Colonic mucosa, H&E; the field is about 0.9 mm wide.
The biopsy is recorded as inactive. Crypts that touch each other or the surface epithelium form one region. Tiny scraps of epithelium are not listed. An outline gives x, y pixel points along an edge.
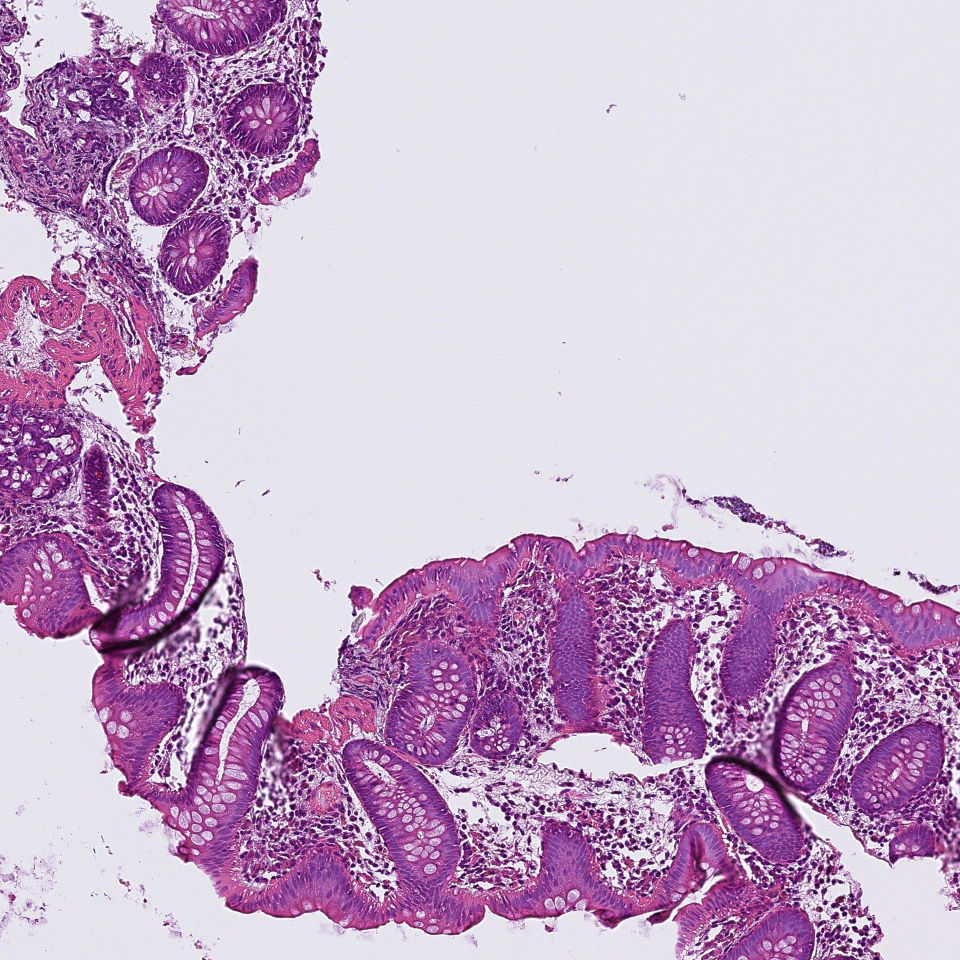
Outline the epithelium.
150,54 137,68 138,83 163,103 176,101 187,91 188,70 177,59 157,53
158,6 174,35 217,57 253,46 287,10 285,0 163,0
274,83 244,89 222,115 227,139 262,158 285,151 299,128 300,110 294,97
195,151 172,145 156,151 137,167 128,182 128,198 142,220 155,227 169,224 205,189 210,170
212,214 199,213 182,220 162,244 159,266 169,284 187,295 205,289 219,274 229,253 229,228
315,139 307,142 304,149 291,163 274,172 259,184 253,195 257,202 270,206 301,189 305,176 313,171 321,158 319,144
255,259 250,258 239,267 226,290 203,315 199,326 205,333 225,325 243,313 257,291 259,266
0,559 0,603 14,607 26,630 57,640 88,631 88,640 103,661 92,676 92,701 113,763 124,777 122,791 161,814 164,824 181,836 179,857 198,866 227,906 241,914 295,918 318,911 359,931 393,922 435,936 464,932 480,923 487,911 516,922 557,918 582,907 610,927 646,913 658,924 670,918 678,927 675,946 683,951 711,920 737,908 747,895 748,883 727,844 708,823 694,823 685,830 672,865 647,900 632,898 609,882 585,837 555,819 542,833 538,873 524,888 475,895 455,886 461,855 458,827 443,797 415,763 445,763 470,719 475,752 493,761 504,759 518,747 524,725 512,699 490,691 479,700 472,667 432,640 408,653 406,685 387,716 387,744 355,739 341,753 346,778 394,864 394,892 382,900 371,897 353,881 345,864 324,848 265,889 248,886 238,872 239,829 256,797 264,746 285,699 282,681 262,666 230,667 201,733 187,782 172,790 152,780 151,764 186,701 180,689 167,682 140,686 126,679 126,657 151,649 186,624 224,569 226,543 210,508 181,485 167,482 156,490 154,516 163,548 157,590 147,600 118,599 105,611 89,595 88,556 63,535 31,536; excluding 254,680 259,688 259,694 255,702 248,707 246,712 236,723 234,730 229,738 226,756 224,759 222,759 220,754 220,743 224,731 228,724 238,715 246,691 246,684 250,680
14,405 7,412 9,419 0,422 0,492 35,502 49,500 69,487 74,466 83,459 83,511 93,525 105,524 111,476 104,453 97,447 84,453 80,432 33,399
349,595 354,610 369,608 372,612 361,633 367,642 379,639 420,598 446,594 470,625 489,628 499,620 504,590 530,562 549,568 561,583 548,643 552,692 562,720 581,734 600,728 603,704 598,673 599,631 594,609 579,581 625,560 656,566 676,584 725,584 742,599 744,611 725,645 719,673 724,694 740,704 756,697 772,676 780,615 799,599 829,595 851,600 911,652 959,647 959,611 939,602 907,604 898,595 862,579 791,558 751,558 742,552 713,551 685,540 644,538 635,533 608,533 578,549 560,536 523,534 480,560 446,559 412,569 378,596 364,586 353,586
681,619 659,632 644,677 642,743 657,764 697,760 707,747 707,724 692,690 697,649
846,655 804,673 775,714 769,748 774,775 749,757 732,753 715,756 705,768 706,785 732,829 774,862 799,858 805,841 802,818 780,784 807,794 823,786 855,714 861,689
939,725 919,719 889,735 857,766 850,792 864,813 877,816 898,809 935,779 946,753
939,842 930,828 925,825 912,825 903,829 890,842 888,857 894,864 901,858 936,858 941,853
815,932 802,911 778,910 718,959 810,959
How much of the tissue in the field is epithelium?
About 45%.